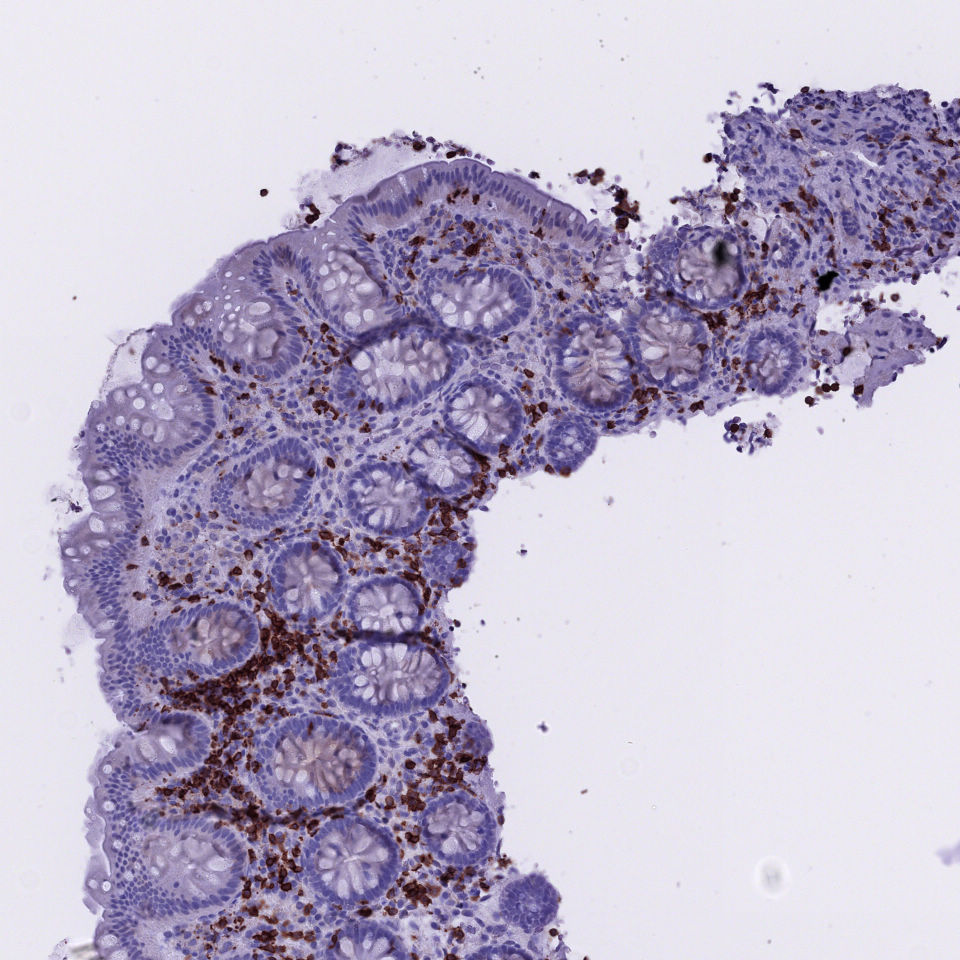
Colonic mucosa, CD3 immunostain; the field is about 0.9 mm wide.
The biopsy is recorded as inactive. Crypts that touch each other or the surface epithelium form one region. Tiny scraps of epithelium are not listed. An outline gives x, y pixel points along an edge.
Epithelium:
625,235 531,181 478,161 418,164 351,196 318,226 253,241 221,258 178,301 170,321 149,330 140,377 113,387 90,409 77,449 90,511 64,532 59,556 63,586 98,641 100,691 128,728 89,778 92,857 84,889 86,904 100,914 94,959 167,959 158,933 223,906 246,876 246,844 228,825 200,812 167,811 148,799 164,779 200,763 212,743 204,720 170,712 153,699 152,680 223,671 245,659 258,638 255,618 229,601 162,612 141,600 147,535 161,491 218,426 219,405 205,367 271,383 299,365 307,329 286,298 284,279 290,277 348,339 333,380 345,412 396,413 443,387 462,365 465,345 522,323 534,297 506,268 441,265 421,283 427,314 407,313 384,278 374,247 378,229 407,221 433,201 465,208 491,203 522,225 589,252 596,280 610,290 628,280
739,240 712,228 653,242 643,270 647,290 620,321 582,313 548,338 562,393 581,408 609,412 626,405 642,381 682,395 706,385 711,348 694,311 725,307 741,294 747,277
519,402 485,377 461,384 444,403 442,431 429,430 417,437 400,463 367,462 349,473 342,494 351,519 390,538 415,534 425,524 434,497 467,490 476,482 485,456 503,454 514,445 522,429
765,327 748,339 743,373 757,392 772,396 782,393 797,377 802,353 791,335 778,328
315,455 298,439 282,438 221,473 209,485 207,505 238,529 270,531 292,520 305,504 315,478
578,417 566,416 560,419 547,434 545,454 552,471 562,476 569,475 581,467 597,444 594,430
300,541 283,550 273,563 271,594 286,618 312,624 335,608 345,573 331,550 317,542
360,583 347,601 357,643 335,659 330,683 345,706 398,717 436,704 451,671 419,637 425,608 414,584 398,576
443,542 429,553 426,562 438,579 451,583 459,582 468,574 471,559 459,543
359,727 320,716 285,720 254,751 248,778 267,804 284,812 349,800 377,767 375,747
336,817 302,846 306,880 330,903 352,907 372,902 397,874 398,845 386,830 364,816
444,795 431,802 420,816 425,845 445,863 475,864 497,846 498,823 475,798 461,792
537,873 509,882 496,903 495,917 525,933 540,931 557,919 558,893 545,877
322,957 410,959 402,940 375,921 350,923 338,929 327,942
466,959 533,959 522,950 508,945 486,946
Epithelium makes up about 45% of the tissue, in 15 regions, 3 cut by the border.